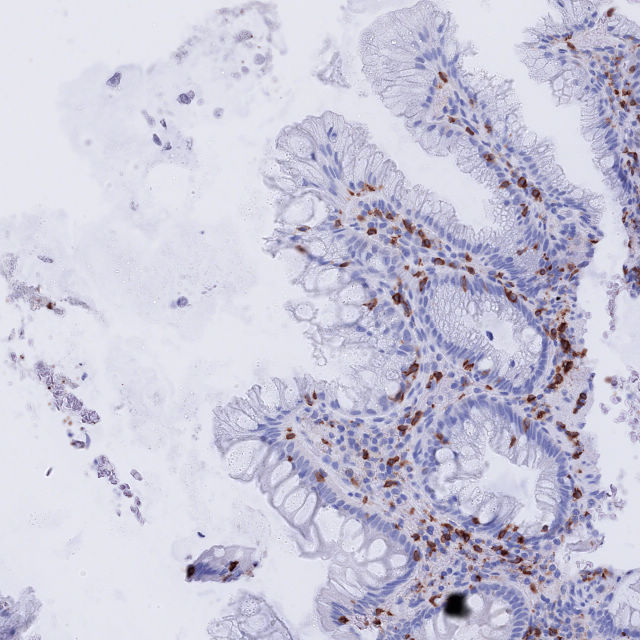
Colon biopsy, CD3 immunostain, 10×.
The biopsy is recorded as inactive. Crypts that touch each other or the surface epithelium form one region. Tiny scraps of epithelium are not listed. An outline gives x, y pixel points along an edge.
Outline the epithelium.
(420, 0) (376, 18) (364, 31) (364, 72) (415, 143) (430, 156) (453, 154) (462, 172) (492, 192) (491, 213) (498, 228) (476, 232) (461, 223) (453, 205) (412, 185) (368, 141) (362, 127) (327, 110) (284, 131) (279, 140) (286, 156) (280, 159) (282, 174) (268, 183) (280, 193) (275, 202) (280, 227) (266, 240) (266, 252) (274, 258) (293, 250) (298, 256) (294, 260) (303, 266) (291, 283) (307, 296) (326, 296) (335, 305) (334, 320) (325, 327) (315, 321) (318, 309) (308, 301) (290, 300) (285, 310) (296, 322) (310, 324) (304, 335) (318, 366) (328, 363) (324, 346) (331, 358) (335, 351) (359, 350) (360, 360) (368, 358) (345, 368) (350, 385) (339, 378) (296, 374) (293, 392) (285, 379) (275, 376) (271, 382) (277, 401) (272, 406) (261, 398) (263, 386) (254, 384) (246, 398) (235, 395) (215, 412) (213, 443) (222, 460) (237, 444) (258, 443) (247, 466) (228, 476) (242, 483) (255, 481) (292, 531) (300, 557) (330, 561) (326, 581) (313, 600) (326, 639) (525, 639) (532, 622) (530, 605) (520, 589) (504, 581) (471, 584) (412, 615) (382, 621) (379, 614) (413, 577) (422, 551) (397, 523) (352, 500) (294, 426) (307, 407) (374, 417) (404, 400) (417, 371) (417, 346) (406, 319) (370, 284) (372, 277) (401, 284) (414, 297) (416, 315) (436, 345) (480, 382) (528, 395) (546, 371) (549, 335) (519, 295) (477, 274) (412, 266) (397, 250) (348, 223) (346, 209) (354, 198) (380, 195) (487, 271) (505, 274) (527, 296) (560, 281) (549, 234) (502, 164) (461, 127) (426, 118) (442, 82) (461, 93) (485, 133) (550, 199) (574, 211) (588, 229) (600, 230) (605, 211) (600, 197) (566, 178) (549, 139) (524, 134) (520, 107) (508, 98) (514, 80) (493, 84) (486, 71) (465, 70) (462, 58) (474, 56) (474, 46) (455, 37) (458, 25) (449, 10); excluding (320, 509) (327, 510) (331, 508) (335, 511) (336, 515) (339, 518) (343, 519) (336, 541) (332, 539) (330, 541) (326, 541) (324, 539) (321, 529) (315, 520); excluding (488, 314) (493, 314) (497, 322) (506, 320) (512, 324) (512, 338) (519, 346) (516, 353) (507, 355) (494, 346) (495, 335) (493, 331) (484, 328) (484, 320)
(553, 0) (561, 21) (555, 21) (548, 13) (541, 23) (525, 30) (530, 39) (518, 46) (523, 62) (534, 79) (548, 83) (558, 103) (576, 102) (581, 106) (582, 132) (591, 141) (594, 162) (620, 208) (624, 225) (636, 231) (639, 185) (631, 178) (622, 137) (603, 86) (579, 59) (556, 52) (554, 45) (583, 34) (607, 35) (625, 44) (629, 52) (627, 98) (639, 125) (639, 25) (619, 13) (611, 0)
(449, 407) (428, 432) (419, 469) (435, 510) (520, 546) (554, 538) (575, 486) (566, 451) (501, 401) (480, 395); excluding (486, 444) (513, 464) (532, 467) (539, 471) (535, 484) (535, 502) (541, 514) (533, 522) (514, 521) (522, 507) (513, 496) (502, 492) (482, 491) (478, 488) (479, 480) (488, 466) (484, 460)
(0, 590) (0, 639) (24, 639) (22, 634) (36, 619) (33, 603) (4, 596)
(259, 562) (250, 547) (240, 544) (215, 545) (206, 549) (187, 565) (185, 577) (191, 582) (220, 584) (236, 582) (242, 578) (252, 579) (259, 567)
(639, 569) (617, 579) (591, 610) (590, 621) (604, 638) (639, 639)
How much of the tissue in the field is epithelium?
About 60%.